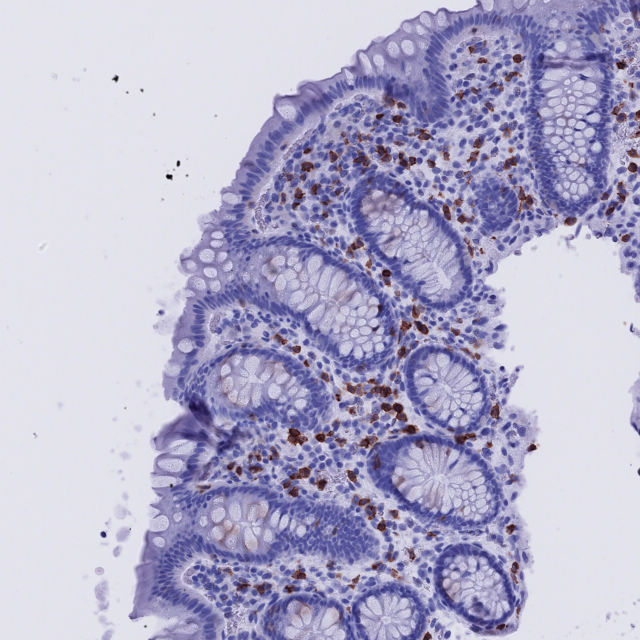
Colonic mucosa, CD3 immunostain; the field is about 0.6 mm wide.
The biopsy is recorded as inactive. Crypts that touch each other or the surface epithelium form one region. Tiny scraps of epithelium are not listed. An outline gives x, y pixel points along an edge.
Epithelium:
(639, 0) (492, 0) (491, 9) (479, 0) (465, 10) (425, 11) (358, 50) (338, 73) (274, 99) (271, 116) (222, 190) (220, 207) (201, 222) (199, 244) (180, 260) (188, 296) (163, 387) (185, 412) (155, 442) (152, 476) (175, 481) (152, 489) (158, 497) (152, 507) (168, 525) (144, 536) (134, 599) (137, 616) (177, 621) (150, 639) (219, 639) (220, 617) (181, 579) (201, 557) (266, 565) (300, 554) (352, 567) (380, 555) (373, 532) (338, 505) (290, 500) (256, 484) (193, 487) (210, 434) (225, 423) (273, 417) (307, 432) (332, 414) (327, 391) (294, 358) (243, 342) (216, 350) (208, 329) (213, 315) (247, 306) (289, 317) (320, 350) (356, 372) (380, 367) (397, 342) (388, 298) (367, 274) (311, 243) (256, 231) (257, 198) (284, 149) (360, 92) (378, 93) (424, 123) (439, 121) (450, 109) (450, 50) (469, 36) (505, 35) (529, 55) (525, 118) (540, 192) (564, 215) (583, 215) (603, 193) (610, 167) (613, 70) (600, 40) (620, 19) (639, 19); excluding (255, 356) (260, 360) (260, 363) (256, 370) (256, 376) (259, 379) (262, 380) (263, 383) (262, 384) (253, 383) (245, 395) (242, 395) (241, 391) (244, 387) (239, 379) (240, 378) (246, 378) (249, 375) (244, 366) (244, 364) (247, 359) (250, 357)
(367, 173) (351, 195) (358, 234) (414, 299) (438, 311) (460, 305) (471, 294) (474, 269) (459, 233) (393, 177); excluding (455, 272) (455, 275) (451, 278) (452, 282) (449, 289) (439, 290) (434, 293) (427, 292) (428, 289) (435, 287) (437, 283) (437, 280) (431, 277) (433, 274) (432, 263) (435, 260) (446, 274) (449, 274) (452, 271)
(488, 179) (482, 183) (476, 194) (477, 207) (487, 227) (494, 231) (504, 231) (517, 219) (519, 201) (508, 185) (499, 179)
(416, 351) (405, 366) (412, 403) (447, 431) (475, 432) (492, 407) (491, 390) (481, 370) (449, 347) (428, 345)
(374, 447) (367, 463) (371, 480) (421, 520) (476, 529) (500, 518) (501, 485) (488, 462) (473, 449) (431, 434) (409, 435); excluding (432, 458) (438, 459) (439, 473) (443, 473) (450, 479) (456, 476) (461, 476) (465, 479) (464, 482) (459, 485) (456, 483) (452, 484) (453, 489) (459, 488) (462, 491) (460, 495) (455, 496) (451, 500) (451, 507) (446, 513) (442, 511) (443, 500) (440, 493) (433, 490) (434, 484) (429, 480) (435, 473) (435, 470) (431, 466) (430, 460)
(428, 611) (410, 586) (389, 582) (360, 595) (350, 614) (333, 599) (293, 595) (273, 604) (261, 627) (270, 639) (419, 639)
(446, 549) (434, 569) (434, 585) (444, 604) (476, 626) (503, 625) (515, 611) (516, 595) (501, 564) (472, 544)
Epithelium makes up about 55% of the tissue, in 7 regions, 2 cut by the border.